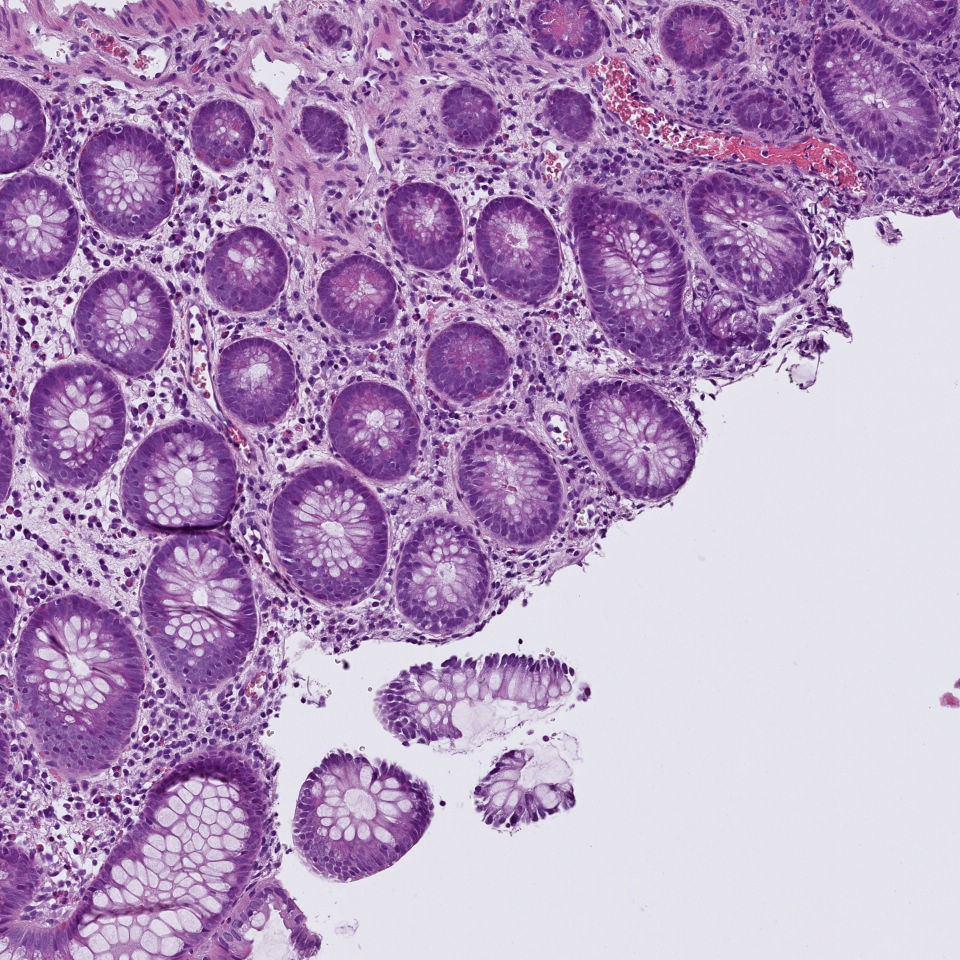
Colon biopsy, H&E, 10×.
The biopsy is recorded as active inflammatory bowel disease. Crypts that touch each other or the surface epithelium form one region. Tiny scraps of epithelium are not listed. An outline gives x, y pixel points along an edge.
Epithelium:
(13, 79) (0, 80) (1, 175) (21, 171) (30, 165) (43, 150) (47, 138) (41, 103) (30, 89)
(105, 129) (88, 142) (79, 161) (78, 181) (93, 220) (109, 233) (131, 239) (152, 231) (170, 214) (178, 184) (176, 167) (164, 144) (138, 126)
(228, 99) (203, 105) (191, 124) (195, 155) (217, 172) (231, 170) (249, 155) (256, 135) (247, 111)
(306, 107) (300, 118) (300, 130) (309, 147) (316, 153) (326, 156) (340, 153) (349, 135) (348, 126) (343, 118) (330, 109) (319, 106)
(324, 13) (313, 21) (313, 34) (315, 38) (331, 50) (336, 50) (342, 43) (346, 30) (335, 17) (328, 13)
(406, 0) (426, 18) (445, 25) (463, 19) (470, 13) (475, 0)
(461, 82) (444, 95) (440, 118) (451, 140) (462, 147) (473, 148) (492, 137) (500, 129) (502, 119) (487, 92)
(528, 14) (533, 38) (556, 59) (587, 59) (602, 45) (604, 24) (590, 0) (539, 0)
(556, 90) (547, 99) (544, 107) (544, 114) (549, 125) (559, 136) (576, 144) (586, 142) (595, 128) (595, 113) (590, 102) (584, 95) (571, 88)
(689, 2) (674, 8) (664, 19) (659, 40) (662, 51) (673, 64) (698, 70) (717, 63) (725, 56) (734, 31) (725, 14) (717, 7)
(735, 104) (732, 115) (738, 125) (746, 130) (778, 139) (789, 129) (792, 120) (788, 109) (769, 92) (754, 93)
(827, 31) (814, 53) (812, 69) (832, 121) (879, 162) (894, 168) (908, 167) (932, 152) (941, 122) (925, 81) (862, 29) (843, 26)
(849, 0) (879, 28) (914, 42) (944, 37) (959, 16) (958, 0)
(15, 176) (0, 191) (0, 262) (26, 278) (44, 279) (71, 261) (80, 237) (79, 214) (54, 180)
(255, 226) (244, 226) (218, 240) (204, 268) (205, 287) (213, 300) (242, 314) (269, 307) (289, 272) (278, 241)
(341, 258) (324, 272) (318, 283) (318, 305) (323, 317) (336, 330) (350, 333) (361, 342) (384, 337) (393, 328) (398, 313) (393, 274) (363, 254)
(408, 183) (387, 202) (389, 232) (400, 254) (414, 267) (428, 272) (446, 268) (458, 256) (464, 235) (459, 206) (439, 185)
(499, 197) (482, 211) (476, 225) (480, 265) (496, 291) (532, 306) (556, 289) (562, 249) (543, 211) (525, 199)
(777, 189) (724, 173) (693, 188) (690, 223) (717, 280) (689, 302) (685, 255) (658, 216) (598, 187) (574, 189) (567, 211) (586, 294) (613, 347) (667, 364) (685, 350) (688, 330) (720, 356) (762, 349) (773, 324) (758, 308) (798, 287) (813, 264) (810, 238)
(86, 362) (49, 370) (33, 390) (28, 414) (33, 463) (69, 488) (100, 479) (126, 434) (127, 409) (116, 380)
(137, 266) (112, 270) (92, 284) (77, 306) (75, 333) (93, 358) (140, 381) (170, 345) (175, 318) (163, 287)
(252, 337) (234, 342) (222, 352) (215, 384) (223, 405) (246, 425) (262, 428) (280, 422) (294, 404) (296, 369) (281, 346) (270, 339)
(353, 384) (338, 396) (331, 411) (329, 438) (338, 453) (369, 479) (383, 484) (399, 481) (418, 454) (418, 417) (396, 388) (376, 381)
(458, 322) (432, 341) (425, 357) (426, 377) (439, 392) (458, 403) (469, 404) (490, 396) (503, 385) (510, 373) (510, 363) (502, 342) (489, 328)
(581, 385) (576, 392) (576, 420) (599, 469) (620, 490) (640, 500) (657, 501) (678, 491) (697, 457) (693, 431) (679, 411) (639, 382)
(0, 412) (0, 506) (8, 494) (16, 456) (10, 427)
(180, 420) (153, 433) (130, 459) (121, 503) (140, 529) (174, 536) (150, 563) (142, 612) (162, 667) (195, 695) (240, 670) (258, 618) (249, 573) (216, 533) (237, 504) (233, 454) (208, 425)
(322, 462) (299, 474) (275, 500) (271, 538) (277, 562) (294, 583) (329, 605) (355, 599) (377, 581) (388, 557) (389, 528) (373, 492) (347, 471)
(454, 503) (446, 513) (415, 525) (396, 576) (398, 608) (433, 635) (452, 634) (475, 620) (491, 580) (487, 557) (472, 531) (454, 517)
(492, 426) (475, 435) (458, 455) (456, 478) (463, 505) (501, 543) (536, 545) (550, 537) (563, 515) (561, 481) (550, 457) (533, 438) (508, 426)
(0, 581) (0, 651) (4, 647) (16, 620) (11, 597)
(69, 595) (33, 615) (16, 653) (15, 681) (45, 766) (54, 775) (86, 777) (106, 770) (125, 748) (146, 663) (121, 616)
(322, 943) (288, 892) (265, 881) (201, 952) (249, 880) (268, 813) (259, 775) (233, 754) (206, 750) (160, 781) (56, 926) (22, 921) (43, 872) (33, 855) (0, 846) (0, 959) (248, 959) (255, 941) (245, 935) (262, 932) (272, 911) (300, 957)
(0, 727) (0, 789) (11, 769) (9, 741)
(346, 752) (332, 754) (310, 773) (292, 818) (300, 854) (317, 873) (343, 883) (398, 861) (422, 838) (433, 814) (427, 793) (400, 768)
(575, 671) (554, 657) (451, 656) (437, 669) (429, 662) (403, 671) (379, 693) (379, 714) (387, 730) (407, 740) (450, 739) (460, 732) (454, 724) (458, 704) (489, 698) (542, 710) (572, 692)
(474, 793) (477, 809) (485, 822) (494, 828) (511, 828) (543, 819) (568, 808) (573, 801) (573, 793) (556, 783) (542, 782) (532, 787) (522, 785) (526, 756) (520, 750) (504, 754)
Epithelium makes up about 45% of the tissue, in 37 regions, 9 cut by the border.